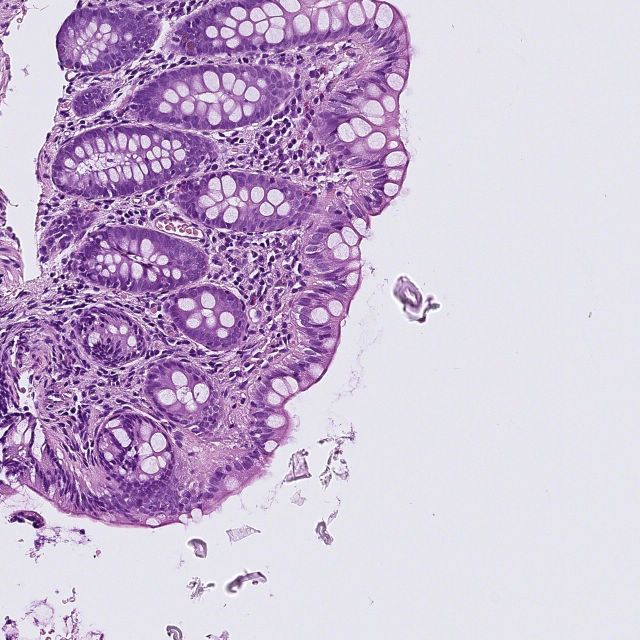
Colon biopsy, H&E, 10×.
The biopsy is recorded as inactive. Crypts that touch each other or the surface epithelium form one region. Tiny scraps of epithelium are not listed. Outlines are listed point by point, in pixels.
Epithelium makes up about 55% of the tissue, in 7 regions, 1 cut by the border.
Epithelium:
396,7 378,0 225,0 188,18 175,32 177,49 192,57 279,52 344,39 371,56 371,67 345,80 312,124 320,141 360,180 327,209 301,186 268,175 218,171 194,177 220,153 212,140 191,130 247,127 263,121 287,98 288,76 270,67 198,65 166,72 135,94 131,111 168,129 99,127 58,152 53,182 76,198 117,199 177,180 180,210 210,228 269,233 309,222 304,253 315,282 293,309 300,321 300,347 264,374 251,394 245,431 211,468 186,476 185,464 158,423 139,413 118,412 97,434 98,472 87,482 60,458 38,417 15,412 0,426 5,474 16,487 34,491 69,515 155,529 179,524 194,512 211,513 265,473 292,427 285,405 322,379 340,344 342,323 363,279 364,238 356,222 369,226 406,178 411,158 395,131 412,47
55,48 60,63 70,70 103,75 149,49 160,26 153,15 142,10 83,8 63,23
112,92 103,86 88,88 76,96 72,102 72,111 80,118 98,113 111,103 114,97
94,214 86,209 77,208 60,213 45,230 40,243 40,256 44,260 50,260 94,224 96,220
75,255 79,273 106,289 133,294 176,290 167,308 171,319 212,350 236,347 246,330 245,308 231,291 209,284 189,287 209,265 192,243 148,228 108,226
94,308 94,340 83,343 86,352 110,368 136,359 146,346 140,325 121,311
157,364 145,381 147,398 190,436 211,437 225,416 224,403 211,380 188,363 165,360